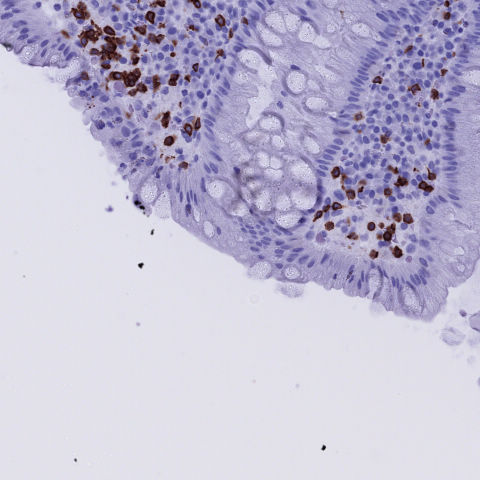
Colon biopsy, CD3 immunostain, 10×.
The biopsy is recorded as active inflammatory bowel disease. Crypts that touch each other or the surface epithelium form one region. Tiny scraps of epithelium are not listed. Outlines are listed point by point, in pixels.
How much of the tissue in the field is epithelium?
About 65%.
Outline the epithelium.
0,0 0,46 25,66 59,74 135,207 171,219 253,276 312,283 431,322 450,291 479,269 479,0 470,0 445,77 437,183 418,215 413,249 397,262 320,247 305,232 383,61 448,0 254,0 202,116 200,155 186,166 169,161 34,0